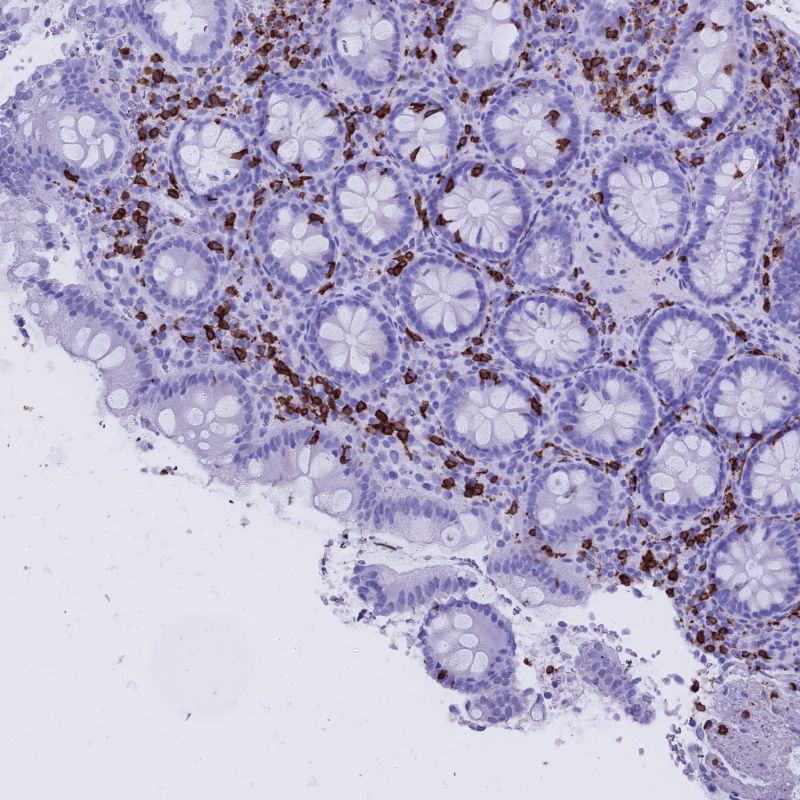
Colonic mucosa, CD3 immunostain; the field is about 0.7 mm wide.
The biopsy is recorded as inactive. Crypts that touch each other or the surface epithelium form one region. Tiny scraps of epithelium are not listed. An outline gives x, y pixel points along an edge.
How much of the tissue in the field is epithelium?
About 55%.
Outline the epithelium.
39,66 0,110 0,227 4,243 14,247 7,279 25,294 24,306 43,339 96,369 109,414 135,420 186,448 223,485 284,488 305,480 313,509 350,525 353,534 386,534 411,546 436,545 455,554 482,541 493,547 482,558 483,569 471,557 403,571 374,562 355,572 352,585 360,602 381,618 426,611 417,634 426,673 444,689 469,698 464,706 468,728 483,732 516,720 546,722 546,698 532,687 522,688 517,677 514,624 497,606 481,600 481,587 502,589 528,610 586,607 589,584 562,556 610,514 612,480 584,462 546,469 526,494 520,539 509,545 501,520 482,506 387,488 334,430 284,424 262,435 255,398 233,371 165,373 119,311 87,286 49,276 44,253 56,253 63,244 58,221 48,219 50,209 36,182 96,182 118,171 128,145 125,124 101,86 95,58 59,58
67,15 69,25 85,36 138,33 170,62 202,67 216,60 225,48 232,0 182,0 189,6 191,18 202,24 184,50 177,45 178,33 170,34 163,27 167,14 155,10 161,3 176,0 76,0
219,116 191,117 170,147 179,183 199,208 216,205 246,188 252,179 252,141 241,126; excluding 211,149 212,153 217,156 218,159 216,163 223,167 222,175 219,176 216,173 210,173 205,179 200,179 199,176 202,173 200,164 202,160 206,158 205,151
270,83 255,103 255,135 265,152 292,174 327,172 343,150 346,127 341,110 308,83 294,79
336,0 329,15 328,45 342,79 360,91 381,91 394,85 403,64 405,35 393,0
402,99 386,121 386,139 396,161 420,176 448,170 427,203 438,235 474,258 511,259 511,275 523,288 559,286 575,264 574,231 556,218 523,240 533,199 520,178 551,180 579,157 583,124 572,95 550,79 531,76 495,101 484,115 481,134 507,172 476,159 451,167 462,135 455,110 420,92
521,0 455,0 442,39 443,55 455,79 479,92 504,79 526,44; excluding 511,24 516,28 516,37 509,47 508,53 502,56 495,43 493,35 498,35 500,33 498,29 501,26
578,0 588,33 604,41 619,38 632,0
747,0 694,0 657,93 664,120 687,139 723,129 739,107 751,64
184,234 155,245 142,264 148,294 172,313 198,306 212,294 221,277 220,265 208,247
272,201 257,218 253,231 266,270 278,282 298,292 319,286 333,273 338,257 329,224 304,202
366,157 340,173 331,187 330,203 347,237 364,251 381,255 407,243 415,230 417,210 401,174 377,158
422,256 399,280 403,314 411,327 428,340 458,343 473,334 486,318 487,286 481,274 466,263 443,254
621,146 604,164 598,182 604,223 644,262 663,260 679,248 680,279 703,305 721,308 737,300 758,264 773,143 750,131 731,136 702,169 695,202 685,176 663,151 643,141
799,236 781,254 773,271 767,307 773,320 792,336 799,336
320,306 309,326 307,347 323,375 360,390 377,386 395,370 400,358 398,335 379,306 361,295
483,370 453,384 442,402 441,418 447,437 465,455 495,461 511,457 534,440 542,404 509,374
514,303 496,332 507,360 548,381 582,374 556,415 560,433 580,452 618,459 639,448 658,419 650,386 673,407 707,392 712,429 727,442 750,446 740,490 760,514 713,548 710,593 727,613 745,620 785,613 799,599 799,523 788,519 799,515 799,376 766,356 727,364 725,330 687,307 664,310 647,326 638,348 645,383 618,367 585,372 601,345 585,309 553,295
689,424 663,429 637,466 639,492 647,508 670,520 685,521 707,512 725,491 728,479 725,449
585,642 573,660 582,681 633,722 649,726 656,718 653,698 640,688 641,681 633,674 632,666 605,642 598,639